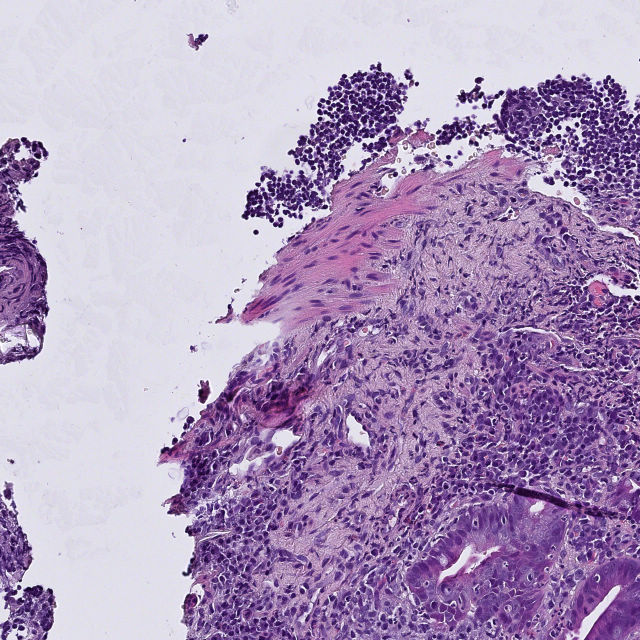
Colon biopsy, H&E, 10×.
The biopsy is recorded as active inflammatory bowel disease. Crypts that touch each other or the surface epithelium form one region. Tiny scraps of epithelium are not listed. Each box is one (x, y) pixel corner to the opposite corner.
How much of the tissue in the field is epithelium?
About 10%.
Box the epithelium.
(406, 488) to (566, 632)
(611, 468) to (639, 521)
(556, 558) to (639, 639)